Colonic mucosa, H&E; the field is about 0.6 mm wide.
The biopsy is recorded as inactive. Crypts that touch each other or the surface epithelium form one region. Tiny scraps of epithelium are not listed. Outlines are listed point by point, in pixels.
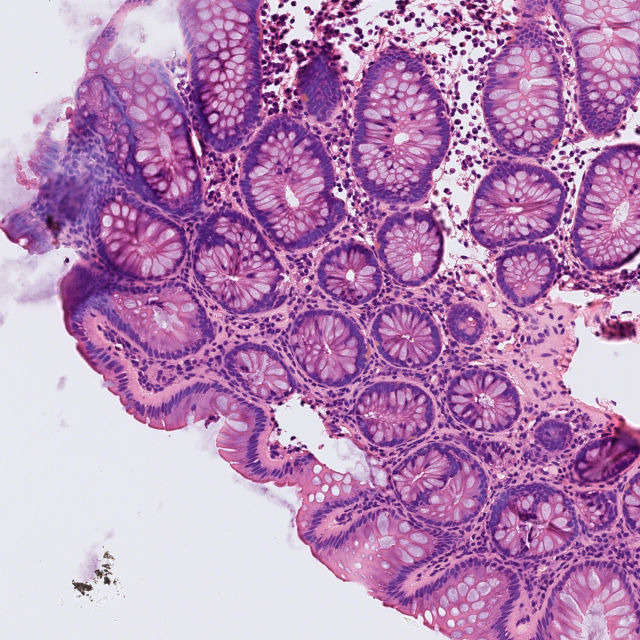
Epithelium:
113,19 87,51 73,111 98,139 118,185 85,172 62,175 65,142 48,131 31,153 26,184 50,213 88,230 99,263 77,265 64,278 64,323 80,356 126,412 162,431 223,419 218,446 236,472 257,484 297,489 298,535 318,561 451,639 579,639 593,604 603,608 610,639 639,639 639,600 626,572 611,560 572,565 525,629 518,621 520,578 500,561 474,556 414,582 462,539 448,529 473,522 489,497 487,473 454,446 431,442 393,468 385,461 371,464 362,479 309,452 270,455 273,421 267,410 219,382 193,382 159,396 139,389 102,338 104,328 164,362 193,356 216,330 194,290 174,277 190,248 186,231 160,213 182,218 203,200 191,123 158,61 118,50 111,57 119,36; excluding 405,507 405,510 401,513 388,508 369,508 362,512 359,516 336,528 332,528 330,526 331,520 338,517 357,501 366,498 374,498 389,491 392,491 395,494 396,499
181,0 195,130 214,149 234,151 261,116 265,0
287,116 273,118 262,128 241,166 245,204 268,238 242,213 221,208 199,228 194,244 194,278 221,308 238,316 256,316 285,302 285,269 269,241 291,253 328,236 346,216 329,154 315,135
327,47 298,72 296,80 308,113 322,122 335,113 344,96 338,60
390,46 369,65 356,96 351,167 373,198 413,205 428,196 452,128 446,102 422,60
518,0 513,34 489,65 481,107 492,138 513,155 539,159 562,136 565,85 555,47 539,23 546,15 573,48 581,122 598,138 614,133 639,92 639,0
0,221 0,228 8,239 29,253 41,255 52,248 53,239 48,228 27,206 15,208
441,224 426,210 394,214 377,233 377,256 360,242 343,242 322,257 318,283 333,300 348,306 362,305 378,295 383,284 382,266 397,283 418,288 434,278 444,261
503,161 472,199 469,231 488,250 506,249 496,263 496,283 510,302 527,308 540,303 556,281 557,259 540,241 558,227 567,193 549,170
637,143 608,147 592,161 581,183 571,231 572,252 586,269 599,274 619,269 639,255
227,353 225,368 245,392 269,403 286,400 295,392 297,380 292,369 272,347 246,341
312,308 290,327 288,346 309,378 327,388 341,388 366,368 365,338 349,316 333,309
354,403 358,429 370,443 383,449 400,447 425,435 436,419 431,397 420,387 400,381 372,385
386,307 372,326 372,336 381,356 405,369 419,370 431,365 443,347 442,334 436,321 425,310 412,304 398,303
451,381 445,393 448,407 459,422 488,436 510,430 519,419 522,400 506,375 490,368 473,367
456,304 447,316 447,326 452,336 457,341 468,345 477,343 483,338 488,326 485,317 471,303
630,432 619,430 589,442 577,454 573,468 581,484 589,489 573,498 540,482 505,491 493,504 487,523 496,551 510,559 535,563 558,556 579,536 576,507 591,533 608,529 621,514 629,530 639,535 639,472 630,479 621,499 611,490 589,488 618,478 635,463 639,444
550,419 536,430 534,439 550,453 557,453 569,445 573,432 565,422 559,419
Epithelium makes up about 65% of the tissue, in 18 regions, 6 cut by the border.